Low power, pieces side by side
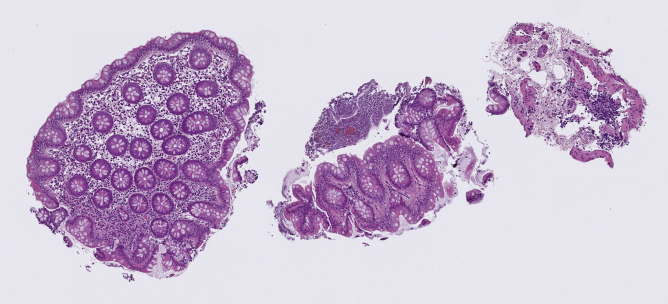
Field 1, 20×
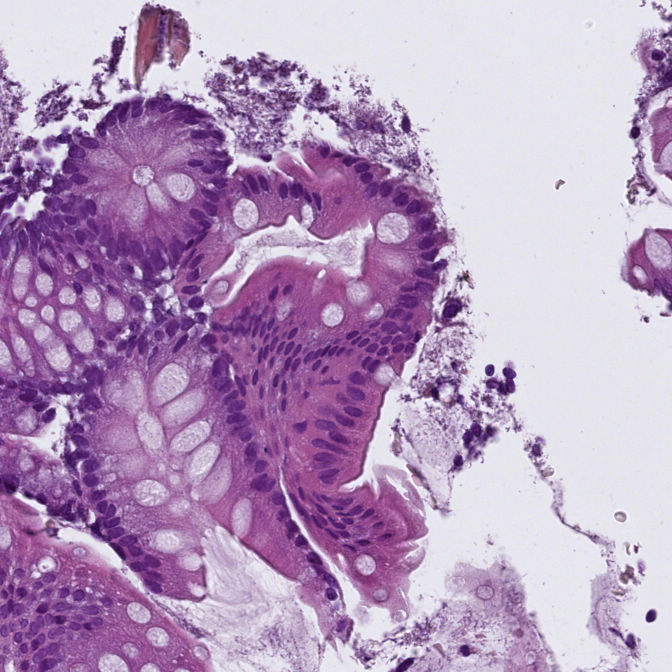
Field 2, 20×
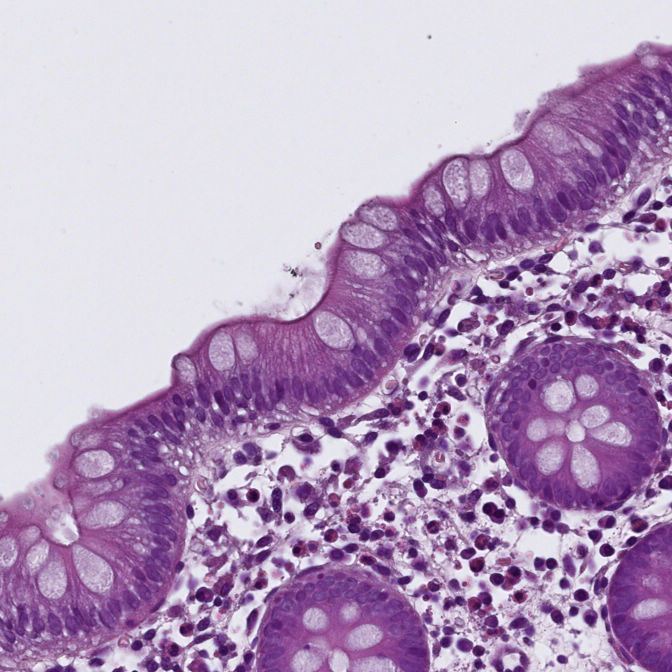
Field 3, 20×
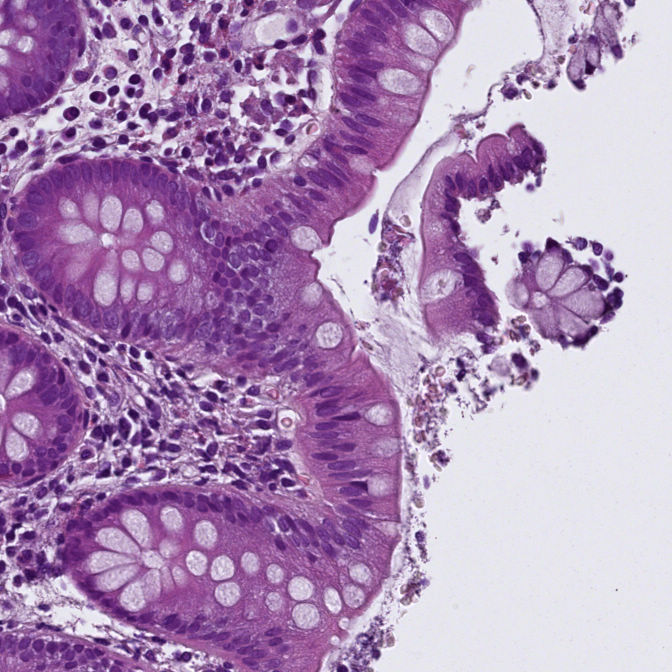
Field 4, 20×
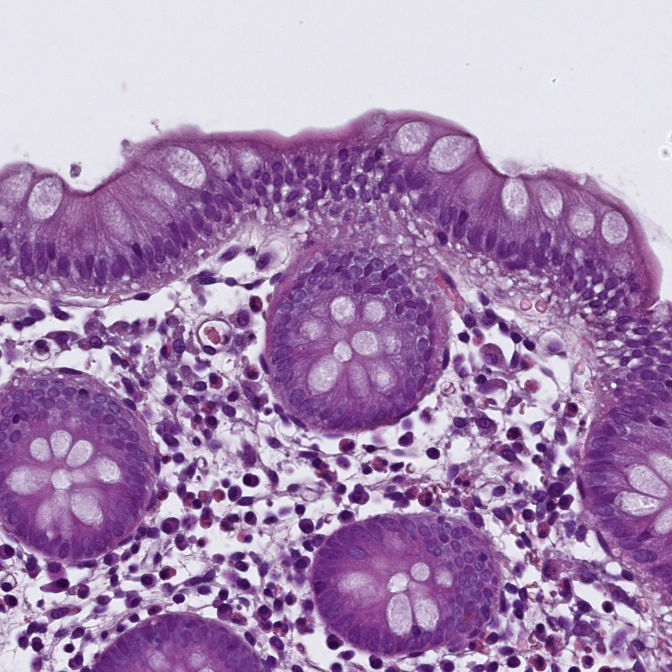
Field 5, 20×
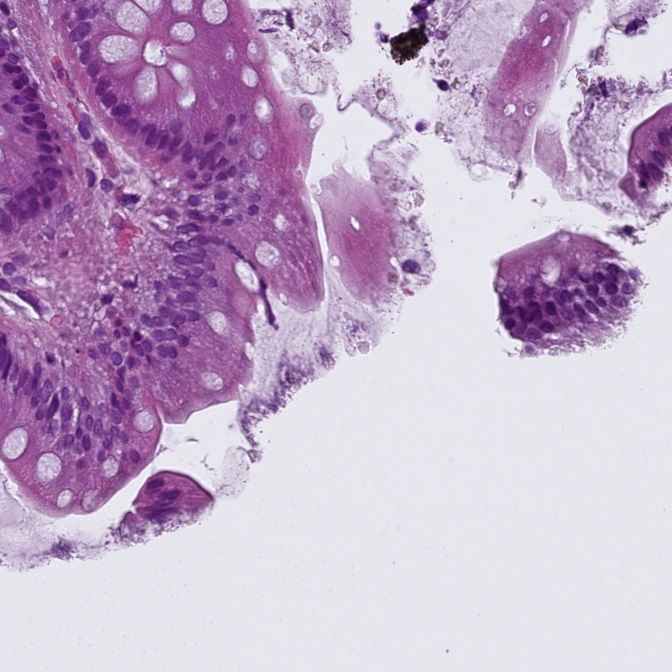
Endoscopic colon biopsy, H&E.
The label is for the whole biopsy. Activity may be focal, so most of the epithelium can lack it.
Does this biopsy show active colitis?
Colonic mucosa without active inflammation.